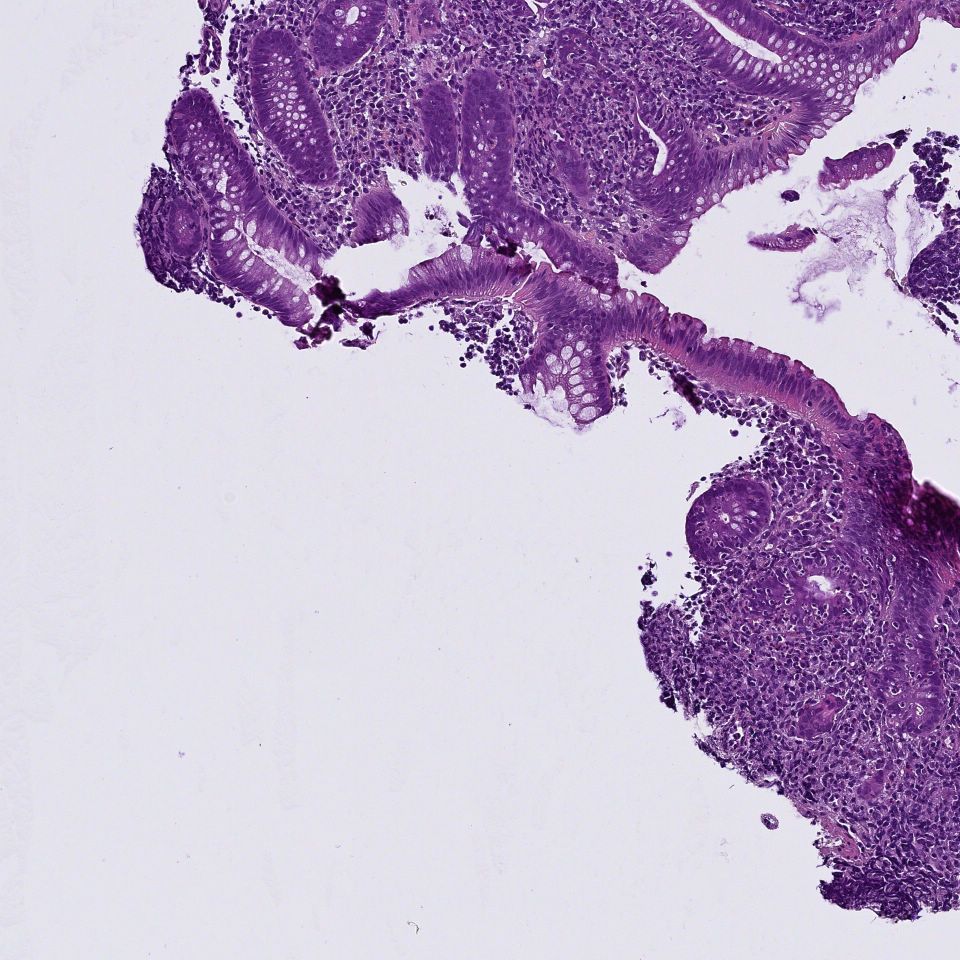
Colon biopsy, H&E, 10×.
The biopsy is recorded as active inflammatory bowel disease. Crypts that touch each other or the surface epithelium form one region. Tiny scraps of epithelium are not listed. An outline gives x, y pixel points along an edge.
Epithelium:
193,90 174,108 169,129 178,155 208,204 209,262 228,286 268,308 284,325 303,331 314,317 310,297 269,264 262,251 276,252 281,260 315,277 322,272 326,252 270,203 249,155 223,124 211,97
269,29 257,37 250,52 251,93 260,127 297,178 312,186 330,185 338,174 334,147 310,87 306,61 289,33
387,0 330,1 316,21 310,40 318,65 335,72 357,61 377,39 387,15
428,86 420,102 422,169 451,190 455,175 471,216 460,218 459,244 411,268 399,288 375,291 357,313 390,316 422,298 511,297 538,331 519,371 524,388 561,389 583,426 612,409 608,357 635,341 722,387 767,397 815,421 847,477 842,535 820,556 754,582 745,608 758,624 849,621 883,604 891,621 889,655 872,680 874,694 904,732 933,730 946,708 935,633 942,603 959,582 959,508 913,476 906,443 891,425 852,415 836,390 799,361 711,336 699,319 624,288 610,252 527,205 513,186 509,101 492,72 478,69 467,77 461,153 451,93 441,83
494,0 518,18 556,20 560,15 560,9 555,0
628,261 659,273 685,247 694,222 726,195 774,172 787,173 795,157 850,113 865,82 913,49 924,20 959,28 959,0 909,0 885,25 843,45 799,34 746,0 634,0 737,87 788,106 781,127 728,148 703,145 631,69 583,30 563,30 563,65 614,76 641,102 628,187 653,224 627,241
175,201 169,206 166,234 173,250 181,256 189,257 202,244 201,219 190,203
391,191 374,190 358,203 354,234 358,244 362,246 390,240 405,229 408,215 399,198
564,144 558,153 558,164 563,177 577,195 587,197 591,180 586,165 573,147
817,230 809,227 801,228 795,223 780,233 765,234 750,242 765,251 793,253 803,250 813,242
895,150 890,144 883,143 863,147 839,159 827,157 818,182 824,187 840,186 845,189 851,182 871,178 887,168 893,161
764,485 749,479 730,479 701,495 693,503 685,524 686,541 692,555 711,562 750,543 771,515 771,502
845,701 838,696 829,696 818,704 806,708 799,720 798,736 804,740 819,736 845,709
Epithelium makes up about 40% of the tissue, in 13 regions, 4 cut by the border.